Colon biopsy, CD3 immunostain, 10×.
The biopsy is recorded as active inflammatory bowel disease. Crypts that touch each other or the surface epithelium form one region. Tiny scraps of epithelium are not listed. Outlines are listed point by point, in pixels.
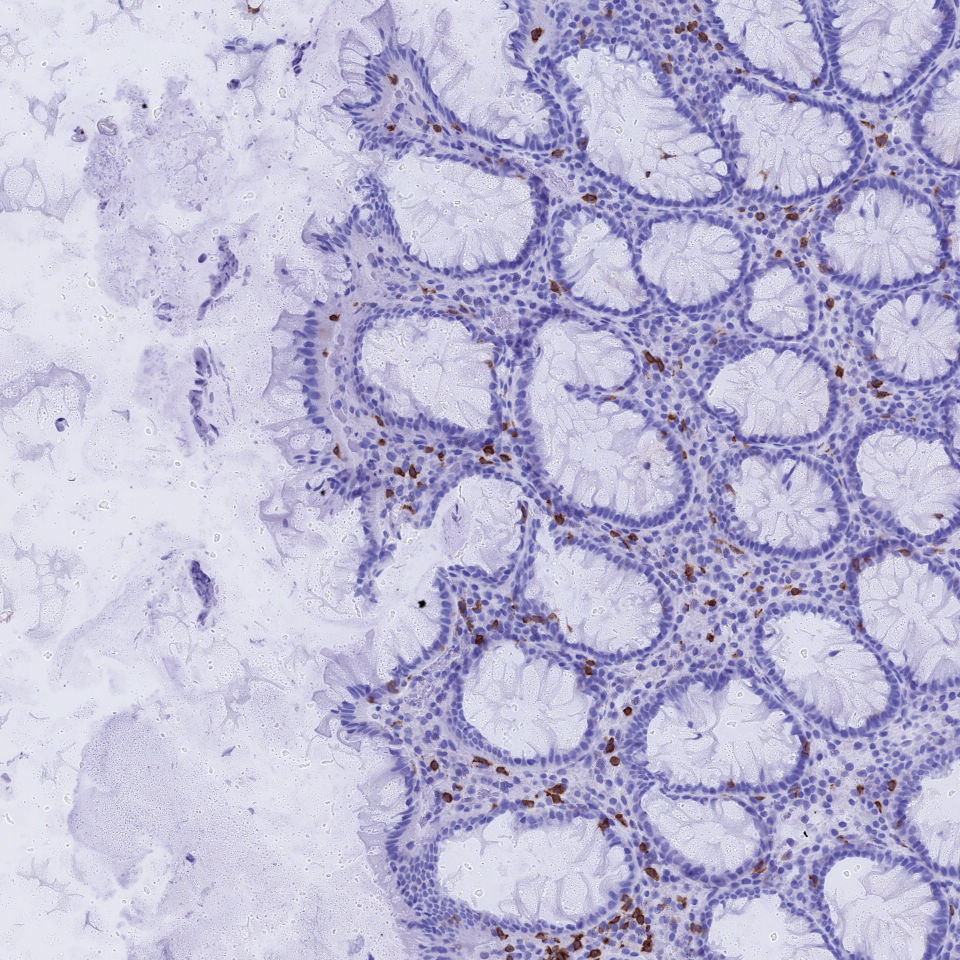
Epithelium:
224,51 227,54 234,55 238,61 245,60 247,66 242,71 241,78 255,82 261,79 270,52 276,47 286,46 287,40 277,38 271,42 249,41 243,37 237,37 225,43
950,0 919,0 928,10 900,50 905,59 892,63 879,53 861,77 861,66 845,57 892,35 902,15 897,0 818,0 822,29 808,0 698,0 727,52 769,84 719,74 698,94 697,111 659,55 608,32 550,42 544,63 564,111 529,65 545,34 546,0 497,0 508,14 500,57 509,101 483,111 460,91 474,68 455,44 445,8 414,30 417,11 380,0 358,28 338,33 340,88 309,114 308,133 331,144 330,122 354,148 341,153 348,164 337,211 313,213 299,233 311,264 287,253 273,265 290,304 270,329 258,400 281,416 267,429 290,469 259,515 274,540 285,540 304,511 329,527 348,510 358,517 332,564 335,581 328,574 323,582 320,573 321,590 328,586 336,605 328,593 304,590 305,599 320,601 322,621 360,631 347,647 320,653 315,733 332,751 357,757 366,773 357,785 364,802 356,833 403,959 473,959 483,944 513,936 567,935 629,898 637,876 632,851 604,813 583,804 529,811 504,800 486,812 435,819 421,834 418,771 369,709 446,650 455,618 449,569 485,585 509,583 520,611 565,648 614,664 651,653 674,618 664,584 648,565 560,529 547,511 658,527 687,505 693,474 675,435 623,394 641,372 631,342 573,309 547,307 525,322 512,347 520,465 544,506 533,507 513,475 464,461 434,488 422,514 399,508 387,515 383,544 387,485 354,465 331,410 335,327 350,329 346,380 363,417 473,450 503,430 503,342 452,309 371,301 364,257 389,249 442,279 515,269 540,245 548,188 527,165 448,152 396,123 389,112 395,91 410,77 452,128 518,150 555,148 569,121 577,157 592,174 671,209 633,231 590,205 567,204 551,228 553,277 573,301 619,318 656,303 705,315 741,295 737,317 758,338 715,332 697,379 705,414 750,444 718,460 704,456 709,518 753,553 810,560 833,549 847,528 842,490 830,465 757,445 802,445 831,432 839,379 823,354 801,344 815,328 817,294 784,257 751,268 741,226 702,210 734,192 789,205 847,181 864,157 864,134 844,108 807,94 830,81 862,103 893,101 945,49 956,19; excluding 438,864 448,841 463,842 475,837 483,852 491,844 483,836 485,829 496,818 508,813 505,823 516,842 523,834 539,830 546,835 570,830 574,836 588,837 587,850 598,852 598,862 591,876 600,880 599,897 595,897 594,885 586,879 582,906 576,912 577,903 565,894 566,878 551,879 537,873 515,882 506,904 516,912 502,908 496,914 451,895 447,877 439,876; excluding 540,568 564,551 570,558 575,553 582,554 581,568 600,568 600,579 606,587 618,583 621,594 630,596 642,618 637,636 631,640 601,640 596,633 588,631 585,620 570,623 566,617 563,626 560,611 550,603 538,576; excluding 438,523 442,552 450,563 436,568 430,588 413,607 425,631 420,639 416,636 412,640 401,640 394,632 390,640 380,643 379,625 387,615 387,605 380,604 385,594 377,587 376,579 395,562 397,542 402,541 401,530 408,523 418,531 428,531; excluding 774,493 785,500 787,508 785,511 778,511 775,515 778,519 783,520 785,533 780,538 777,538 773,531 766,530 765,520 761,516 762,513 772,507 772,495; excluding 753,467 755,467 760,471 757,478 763,485 763,489 761,493 762,502 760,504 755,503 751,500 748,500 745,503 742,503 739,494 740,489 744,487 751,478 751,470; excluding 735,371 738,374 736,382 744,385 736,391 741,398 739,400 731,400 717,397 715,401 712,402 709,396 713,393 713,384 717,377 725,369; excluding 451,367 457,372 456,381 458,383 471,383 473,388 479,390 487,399 486,405 483,402 478,404 463,400 460,403 462,409 459,421 450,418 447,414 447,376; excluding 750,365 757,364 764,369 765,375 777,389 780,389 783,385 787,386 792,383 801,383 806,390 807,396 812,399 809,410 804,414 795,415 793,421 789,422 785,416 791,412 791,406 786,402 780,405 774,415 765,423 760,425 755,423 748,426 747,422 750,416 749,405 753,391 746,385 748,383 758,383 760,381 755,374 747,372; excluding 378,340 385,337 391,337 395,333 400,333 406,340 410,349 416,355 414,359 411,359 409,361 409,369 416,369 418,371 421,371 431,365 437,365 440,368 441,371 439,373 440,376 436,389 434,390 429,384 428,390 419,393 423,395 423,399 418,399 415,395 415,392 411,388 412,381 407,376 405,380 401,377 399,362 394,359 391,361 383,356 379,356 376,353 378,350 380,350 380,346 377,342; excluding 548,330 561,330 576,345 584,338 597,349 596,359 585,364 581,362 578,353 565,359 566,368 562,371 562,376 555,379 557,383 553,398 559,407 581,408 605,422 604,427 610,434 607,449 625,460 627,466 633,468 633,474 630,477 621,469 616,472 616,480 624,482 633,489 632,498 625,505 620,502 618,489 614,487 605,490 598,472 574,459 567,445 563,447 563,456 556,466 555,473 553,474 548,468 554,456 547,443 545,425 535,407 535,383 540,381 541,363 546,359 548,342 544,335; excluding 672,235 682,236 689,240 697,231 704,232 703,287 700,287 693,278 680,283 670,277 670,269 680,259 678,256 663,255 665,246; excluding 606,226 607,231 602,236 596,237 588,241 582,253 579,256 577,256 575,259 572,255 573,248 577,245 578,236 580,234 585,233 584,228 589,225 594,224 600,230 601,223; excluding 394,203 397,202 400,205 400,208 406,212 403,216 405,217 409,216 410,218 408,221 413,226 414,225 417,226 422,225 423,224 423,221 426,219 427,217 429,217 431,215 433,215 435,217 435,219 432,222 429,221 428,224 426,226 426,228 420,234 415,230 412,230 411,236 414,239 414,241 412,242 408,239 409,238 409,230 400,222 396,216 396,208 394,206; excluding 392,168 403,162 405,156 411,156 422,167 427,164 431,170 438,169 441,164 444,164 441,171 444,179 459,177 459,183 464,189 468,187 467,180 470,176 496,180 497,185 486,193 469,191 468,196 472,200 483,201 488,197 501,195 510,183 521,186 527,194 522,200 515,202 513,207 525,209 524,221 517,238 511,242 511,253 505,253 505,239 498,237 491,230 474,233 477,241 475,249 469,250 464,243 451,254 447,252 445,244 433,248 430,245 433,241 442,237 445,241 447,240 447,229 454,225 455,214 452,207 445,201 434,205 429,197 412,204 407,202 403,206 402,202 409,198 403,197 396,186 388,180; excluding 745,112 755,111 759,106 773,108 776,122 781,120 794,122 788,133 790,136 794,136 803,125 809,124 813,134 803,143 799,153 802,157 808,157 809,160 793,166 789,153 784,150 778,160 770,163 763,162 758,166 757,157 747,143 747,133 742,126; excluding 597,54 621,66 636,90 654,103 655,117 647,129 664,136 654,149 656,165 641,180 632,178 633,161 615,144 603,150 587,125 592,110 588,79 602,79; excluding 587,50 590,52 590,56 588,59 589,68 583,75 585,78 584,82 580,85 577,83 571,73 567,69 567,66 569,63 568,59 573,58 575,63 578,61 579,54 582,51; excluding 765,18 771,20 772,29 779,35 778,42 782,50 781,56 775,55 768,49 761,56 754,52 753,42 758,32 764,29 763,20
940,69 926,86 912,109 910,131 918,150 931,162 944,169 959,171 959,137 951,143 941,125 949,107 958,99 954,91 959,83 959,57
223,236 218,238 218,250 222,255 222,260 216,264 218,272 209,275 211,285 210,295 199,304 196,316 197,320 203,318 208,308 212,308 231,299 230,296 220,297 219,294 232,277 237,277 238,261 228,248 228,240
861,180 815,219 817,266 838,285 883,293 857,315 855,341 874,376 905,389 947,383 959,369 959,301 921,284 959,273 959,176 932,197 888,176; excluding 892,335 898,333 903,337 905,341 914,339 915,341 913,343 913,347 918,352 922,350 928,351 926,361 924,363 915,361 911,353 908,352 903,355 900,352 895,351 893,349; excluding 886,235 882,242 863,244 855,256 843,256 834,245 834,240 845,234 844,226 857,221 864,226 870,225 874,232 880,231
198,348 192,356 197,377 193,380 195,387 187,394 187,398 191,406 189,413 192,423 199,435 204,440 211,443 213,440 208,435 208,431 212,430 217,435 219,434 219,431 215,425 207,423 200,415 200,411 203,407 202,397 205,395 210,403 214,401 213,393 207,391 208,381 205,376 211,377 213,374 219,374 219,369 223,368 224,365 220,361 215,361 210,350 207,352
959,393 940,404 938,429 885,418 847,444 855,499 890,537 852,560 841,609 784,600 760,617 750,647 779,700 738,663 672,680 623,725 615,759 664,863 705,889 773,847 774,827 743,798 802,776 810,745 793,709 858,738 894,718 899,678 922,693 959,687 959,576 915,548 959,530; excluding 662,815 671,819 676,814 684,815 688,811 698,811 701,813 701,816 699,818 689,817 683,824 684,826 693,829 696,826 704,825 706,823 712,823 714,826 717,824 717,828 721,830 723,837 717,841 709,841 707,838 705,839 704,859 702,861 673,844 671,839 673,838 676,840 678,835 676,832 669,831 660,821; excluding 660,714 662,715 662,723 679,725 687,728 692,733 691,736 682,741 685,754 691,758 690,765 681,768 686,771 682,775 679,771 674,771 673,767 675,764 672,761 661,757 663,755 668,755 670,752 666,744 661,744 657,752 654,754 651,754 648,751 648,735 652,732 649,728 651,723; excluding 732,683 740,685 759,698 760,701 753,706 753,714 750,719 752,722 763,723 772,713 778,714 772,723 771,731 765,732 757,738 761,749 768,744 774,748 776,753 769,755 766,759 762,752 756,754 756,747 750,746 749,769 736,761 715,759 720,742 713,730 719,723 722,711 730,704 728,694; excluding 780,620 790,619 792,613 811,614 839,625 834,627 837,644 852,648 861,658 862,683 870,692 860,708 848,704 840,689 817,672 802,677 785,676 786,670 777,660 783,659 784,632; excluding 908,578 915,579 918,591 922,589 929,592 935,589 939,591 940,602 933,606 926,616 929,620 937,618 940,612 945,614 943,617 950,622 951,626 948,627 945,634 942,631 940,632 937,640 923,640 917,623 906,618 899,604 899,600 905,594 904,583; excluding 903,564 906,573 902,576 895,575 893,577 896,587 887,592 884,597 877,598 865,592 865,587 872,580 881,578 882,567 887,560 899,561; excluding 912,440 917,446 943,452 946,458 936,469 947,478 948,489 937,501 934,511 910,513 906,522 901,505 881,491 879,481 867,482 870,473 864,460 869,450 881,450 890,442 899,446
194,560 189,567 188,576 202,606 196,616 196,620 200,628 205,628 206,620 211,609 218,603 216,597 218,588 214,579 202,569 200,563
483,635 451,676 448,734 465,752 502,767 549,770 578,761 599,728 604,693 597,677 509,629; excluding 568,673 572,679 571,701 576,702 580,708 575,714 578,717 575,724 576,736 578,738 574,741 567,739 562,745 560,743 561,738 556,731 549,727 544,730 544,745 538,747 530,743 527,745 530,748 527,751 523,750 516,755 510,749 503,748 492,742 466,717 464,702 468,698 465,696 471,694 484,697 491,686 495,686 494,696 485,700 486,706 492,711 489,722 493,724 495,731 497,726 504,724 505,728 509,730 515,725 516,719 514,717 508,719 502,716 500,710 502,708 512,708 513,705 509,703 514,699 520,698 520,691 525,678 524,672 527,667 531,666 539,677 538,696 547,702 553,699 558,692 557,687 550,686 550,677 556,674 561,680; excluding 522,654 523,660 520,663 516,663 512,660 510,662 511,663 510,666 505,661 502,663 503,668 501,676 498,679 496,679 493,676 485,685 483,685 481,683 481,681 486,673 486,670 489,667 493,666 495,661 494,659 498,657 500,654 498,651 506,645 510,644 513,646 513,648
959,738 931,751 899,784 892,805 891,823 913,851 912,855 865,842 838,845 812,865 808,876 807,907 799,906 784,894 762,885 715,894 704,903 695,926 697,958 741,959 740,955 727,955 719,942 709,938 713,923 728,915 744,914 754,900 776,896 777,909 785,914 783,919 788,932 804,940 791,948 788,959 875,959 876,938 865,925 851,938 849,945 844,944 845,937 850,934 848,910 825,889 826,877 838,862 860,858 872,863 861,880 864,887 868,888 874,877 893,876 894,886 884,897 886,901 909,892 918,893 910,909 922,935 922,953 917,959 933,959 947,936 950,922 946,899 934,875 938,873 959,880 959,853 953,850 945,852 940,847 934,849 916,818 924,796 922,782 925,779 946,778 952,773 953,765 956,762 959,765
Epithelium makes up about 55% of the tissue, in 10 regions, 5 cut by the border.